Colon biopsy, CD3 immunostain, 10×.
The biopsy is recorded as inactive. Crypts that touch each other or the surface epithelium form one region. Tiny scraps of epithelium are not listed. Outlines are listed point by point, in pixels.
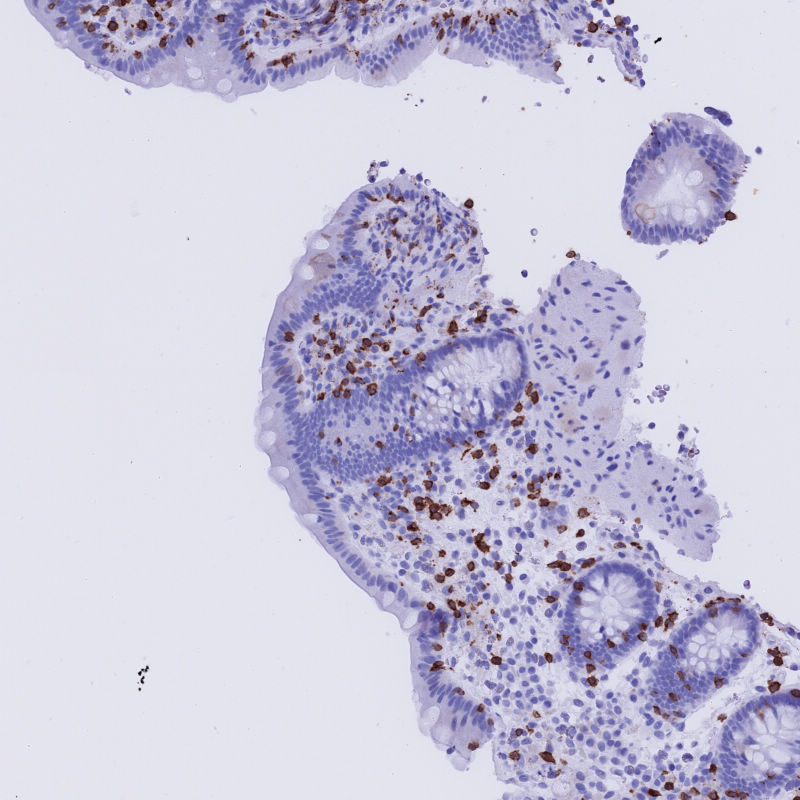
Epithelium:
23,0 55,44 85,67 146,90 173,84 232,101 268,86 280,92 331,73 366,86 384,87 406,79 434,51 473,67 489,68 496,60 536,80 555,84 562,80 558,73 563,63 531,3 499,10 445,10 361,46 339,43 266,58 247,33 252,14 268,7 290,18 302,18 318,11 322,0 197,0 175,33 143,49 124,48 93,20 97,4 105,0
712,120 669,115 638,149 619,205 622,227 635,242 703,243 729,220 746,154
398,175 370,181 342,202 309,239 276,298 263,339 256,443 301,526 407,635 412,691 420,718 432,720 433,742 471,754 493,740 497,719 447,664 450,613 364,554 335,491 472,447 523,397 532,377 526,344 504,329 459,336 379,383 314,399 297,358 298,342 323,318 345,310 373,314 380,306 383,284 366,241 373,215 388,204 411,207 426,195 415,178
633,563 601,563 572,587 558,615 556,640 573,673 613,670 644,642 659,610 659,593
755,609 722,598 677,629 648,681 656,714 668,721 692,715 742,673 762,645
799,689 750,699 722,726 714,774 726,799 767,799 799,776
Epithelium makes up about 45% of the tissue, in 6 regions, 2 cut by the border.